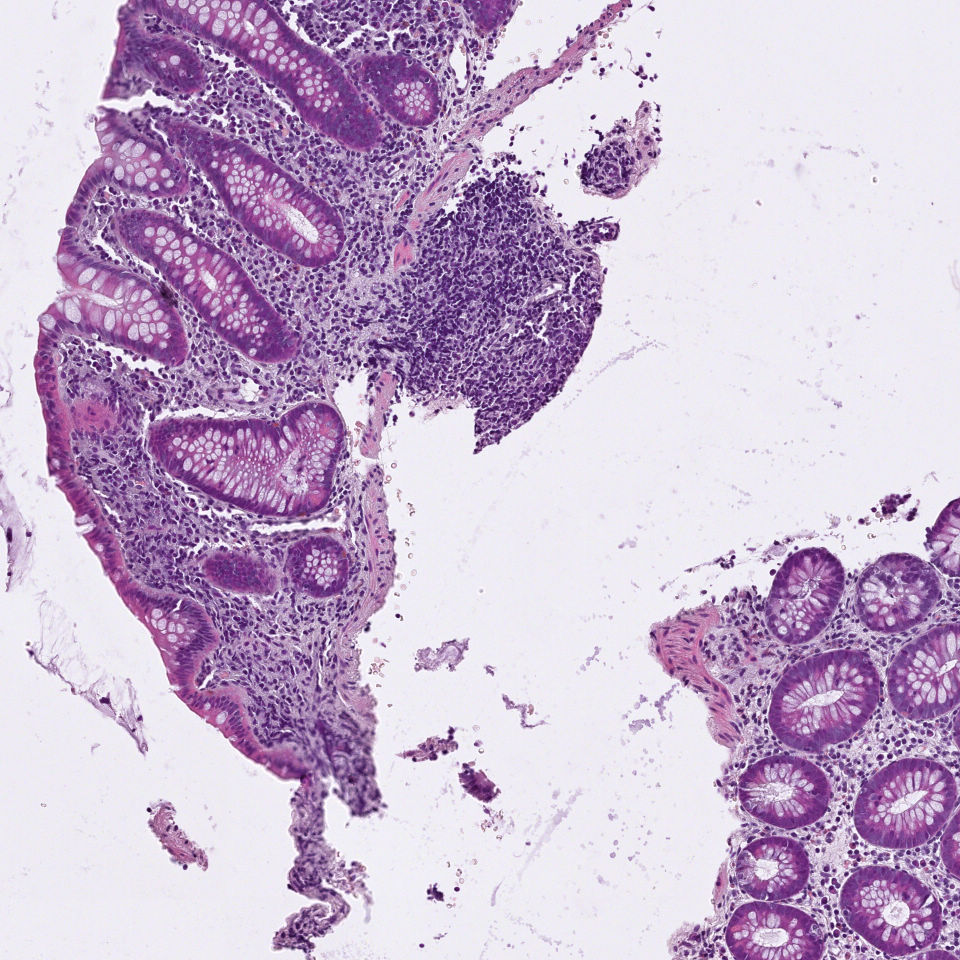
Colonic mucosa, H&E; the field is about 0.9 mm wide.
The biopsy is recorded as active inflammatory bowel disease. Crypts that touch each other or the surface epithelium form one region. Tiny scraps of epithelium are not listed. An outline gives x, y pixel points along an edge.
Epithelium:
101,105 100,116 94,118 101,154 79,183 66,210 65,226 58,231 56,267 64,289 57,291 55,301 38,323 33,367 46,425 48,472 71,506 76,526 87,526 81,535 105,575 152,636 179,699 246,758 282,780 298,781 308,776 308,770 288,751 265,750 256,741 236,691 200,689 196,685 201,663 218,640 206,613 194,601 153,591 130,575 114,533 77,475 67,409 59,388 61,343 70,336 96,339 168,365 180,364 188,350 171,295 130,271 100,260 83,245 82,220 97,193 118,188 138,196 163,198 181,193 189,179 163,146 135,132 114,108
120,8 106,100 128,97 142,78 182,93 203,86 203,66 189,47 144,29 143,18 157,16 240,57 280,87 321,132 358,150 376,145 380,125 340,66 303,40 266,0 128,0
169,126 170,140 206,174 249,232 309,268 340,256 346,241 342,221 315,192 235,139 186,122; excluding 291,209 299,211 317,230 318,237 315,242 310,241 301,231 294,227 288,217 288,212
362,60 361,82 392,117 415,128 428,126 438,118 443,102 441,89 423,67 395,55
466,0 474,22 485,31 500,26 512,10 512,0
119,219 117,232 124,245 150,263 248,359 270,364 296,351 298,336 232,256 178,220 136,209
346,425 334,408 307,402 278,421 170,418 149,433 149,446 184,483 242,510 292,521 320,511 331,498
959,498 942,511 925,543 932,563 954,578 959,578
204,565 213,583 244,594 268,595 278,582 263,561 237,552 218,552
295,544 288,551 286,564 297,588 323,599 337,595 347,586 351,561 335,539 312,536
823,547 792,555 773,581 765,617 772,634 785,644 803,644 819,635 840,603 846,573
913,554 890,553 883,556 858,581 855,591 857,614 867,627 877,633 897,634 919,624 940,595 941,586 937,575 925,561
959,623 921,636 893,662 887,674 888,694 904,716 927,720 959,704
751,765 741,776 737,792 743,808 758,820 796,829 826,812 830,784 808,760 781,754
864,652 824,653 784,674 772,694 769,723 781,741 802,751 817,751 850,738 865,725 880,696 880,677
944,766 930,758 906,758 866,782 854,807 854,824 860,835 875,846 897,850 921,845 932,837 952,812 958,795 956,782
460,776 461,780 465,783 465,788 478,798 489,801 494,796 493,785 485,780 485,776 482,773 475,773 468,768
751,843 736,860 735,878 754,900 733,914 725,930 731,953 737,959 820,959 826,946 819,925 801,910 780,903 805,886 811,870 806,852 787,837 768,836; excluding 754,935 761,929 782,929 787,933 788,939 780,946 765,946 755,942
847,881 840,897 846,920 883,952 907,956 938,938 943,926 941,907 913,875 887,866 868,866; excluding 893,900 905,903 909,909 909,916 907,920 900,926 889,924 882,915 883,909
959,810 944,834 941,845 941,855 945,865 958,878 959,878
Epithelium makes up about 35% of the tissue, in 20 regions, 7 cut by the border.